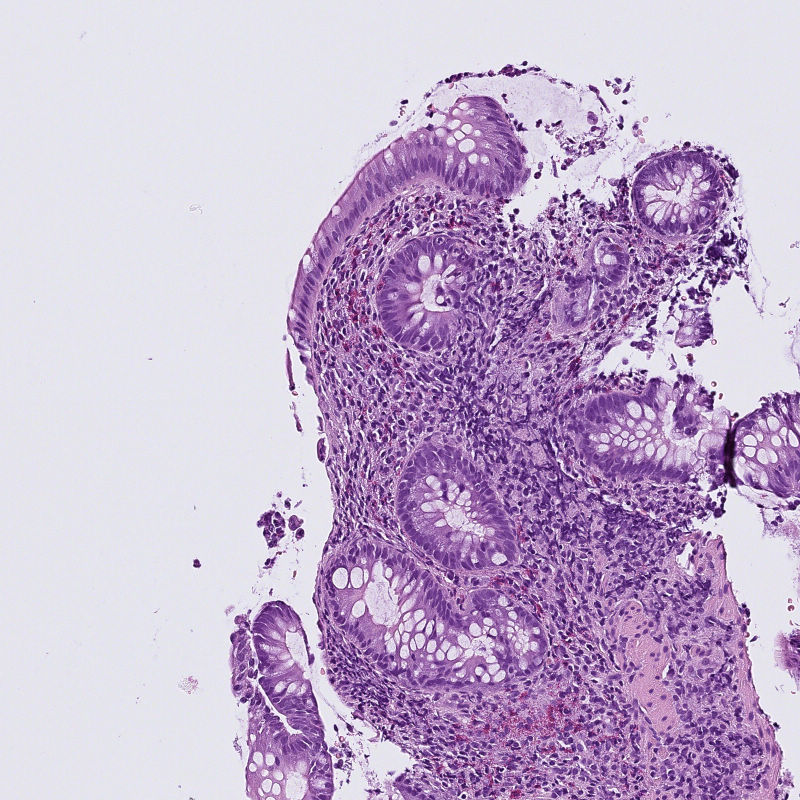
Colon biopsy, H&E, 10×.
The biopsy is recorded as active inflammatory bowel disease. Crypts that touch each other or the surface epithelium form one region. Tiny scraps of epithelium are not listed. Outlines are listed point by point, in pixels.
Epithelium:
495,99 459,98 441,112 440,125 429,124 378,153 333,206 298,264 287,331 307,369 314,363 311,335 321,283 335,255 368,216 421,181 486,200 523,188 530,176 525,149
447,236 413,240 394,255 377,285 375,301 386,332 423,353 449,343 456,322 451,308 475,276 474,258
615,237 600,236 587,252 583,266 563,275 553,319 564,331 578,329 595,319 626,276 630,260
703,154 673,152 652,161 638,175 632,202 645,228 676,238 696,232 716,216 724,188 720,172; excluding 692,178 691,192 688,198 688,202 684,206 678,202 675,202 672,200 665,200 658,194 654,195 647,195 646,194 646,188 647,187 654,187 656,189 664,192 673,191 677,194 679,194 683,189 685,181 689,177
575,429 587,462 611,479 684,484 706,476 715,487 746,485 783,500 799,494 799,393 776,395 732,423 730,410 715,408 689,375 672,385 657,378 641,394 594,399
704,309 694,307 683,316 675,338 680,347 696,348 701,346 710,337 713,330 713,323 711,317
425,444 410,458 396,493 396,513 409,539 452,572 510,565 516,539 490,478 451,443
239,614 230,636 231,691 247,705 245,778 251,796 289,799 288,774 299,772 306,781 300,799 332,799 325,726 312,684 286,641 288,633 304,633 299,615 283,601 268,603 252,623
330,560 324,601 334,621 405,686 495,693 544,662 542,625 501,589 457,602 429,571 377,541 356,541; excluding 376,565 381,566 381,575 397,598 399,616 392,625 377,622 366,603 367,590 376,578 374,572
798,629 788,635 781,634 779,636 779,641 778,642 781,649 780,651 781,663 793,678 798,678 799,677 799,630
433,799 427,796 419,788 415,787 413,781 405,772 403,772 395,780 385,784 385,799 378,798 373,795 370,795 367,799
Epithelium makes up about 30% of the tissue, in 11 regions, 4 cut by the border.